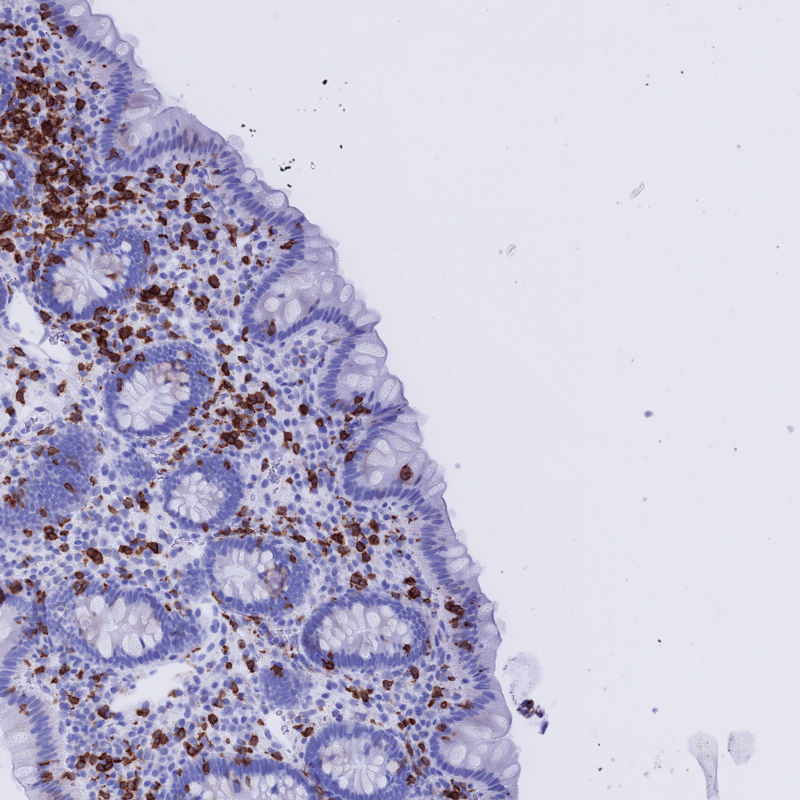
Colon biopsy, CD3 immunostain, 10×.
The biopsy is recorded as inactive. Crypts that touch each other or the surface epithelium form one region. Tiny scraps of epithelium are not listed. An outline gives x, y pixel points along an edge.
Epithelium:
0,61 0,117 15,99 14,78
29,0 103,85 98,152 105,168 133,175 169,159 199,164 223,201 276,242 271,268 240,312 242,330 268,346 312,328 333,335 316,396 329,414 365,421 364,436 341,463 343,491 356,503 385,502 397,510 449,614 451,661 463,699 435,727 429,755 446,775 474,784 482,799 519,799 513,714 495,675 503,641 497,605 483,591 477,564 453,526 447,481 424,447 420,414 387,365 388,347 376,328 380,314 345,278 332,241 250,166 240,144 165,102 136,57 138,40 125,37 112,16 94,12 90,0
0,144 0,219 25,203 33,184 33,172 23,155
146,239 139,231 120,228 66,239 47,257 39,284 43,300 58,315 76,321 122,305 149,274
208,353 186,341 167,341 135,354 104,388 107,422 127,438 159,437 178,428 214,382
91,432 71,429 59,437 20,486 0,501 2,532 20,535 55,524 84,503 102,457
241,462 210,456 183,464 162,485 163,509 190,531 208,531 225,523 245,498
201,620 141,587 96,579 35,597 0,588 0,727 28,799 81,799 51,704 24,680 43,641 59,641 104,667 135,670 199,648 208,637
179,574 188,597 210,595 222,608 243,615 283,616 302,604 313,585 313,570 305,559 259,537 213,541
302,631 309,658 331,672 407,666 429,653 432,623 420,610 388,596 358,592 322,605
168,799 321,799 318,788 290,764 237,755 191,762 178,773
258,670 260,693 272,705 281,709 299,705 316,685 316,680 310,673 279,664 265,664
308,744 309,774 344,799 404,799 414,784 407,755 385,730 333,723
Epithelium makes up about 45% of the tissue, in 13 regions, 7 cut by the border.